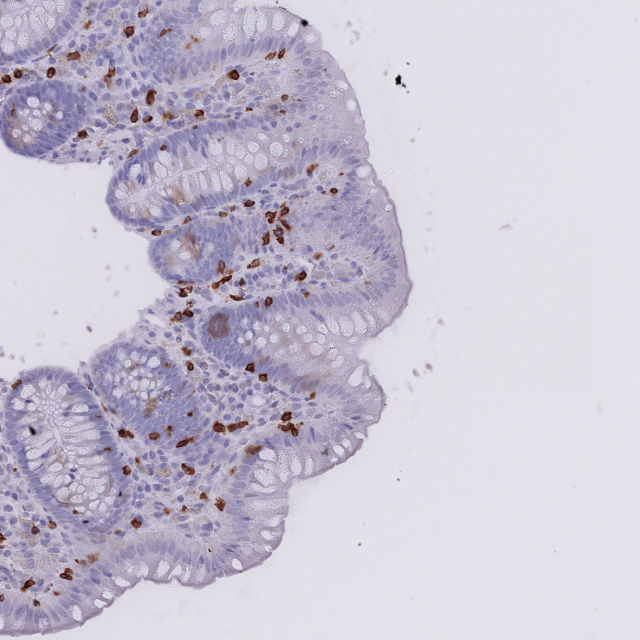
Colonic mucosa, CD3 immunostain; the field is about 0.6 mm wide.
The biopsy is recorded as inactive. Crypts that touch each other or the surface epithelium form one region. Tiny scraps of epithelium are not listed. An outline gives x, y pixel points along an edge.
Epithelium makes up about 70% of the tissue, in 3 regions, 3 cut by the border.
Epithelium:
93,89 80,81 56,78 13,89 0,111 3,144 26,159 50,155 87,123 97,101
281,5 180,0 150,21 137,62 154,82 184,85 262,60 285,67 286,87 255,112 178,130 137,149 111,178 104,202 119,223 155,230 331,167 329,184 264,217 188,222 152,241 147,255 155,273 177,287 208,284 251,257 292,249 342,250 359,259 365,277 349,288 302,288 222,305 199,328 201,346 218,361 295,396 321,400 334,413 250,442 218,500 223,530 211,546 163,533 128,540 118,531 131,509 132,472 96,396 146,442 208,466 219,436 196,384 165,348 115,341 92,359 94,392 60,365 22,373 2,403 2,437 35,499 74,536 77,554 41,599 0,589 0,637 54,636 84,627 144,582 199,591 262,566 284,540 292,490 354,457 387,408 385,389 362,352 404,314 414,290 398,206 371,161 362,105 347,73 309,20
0,66 24,65 57,47 75,31 87,0 0,0